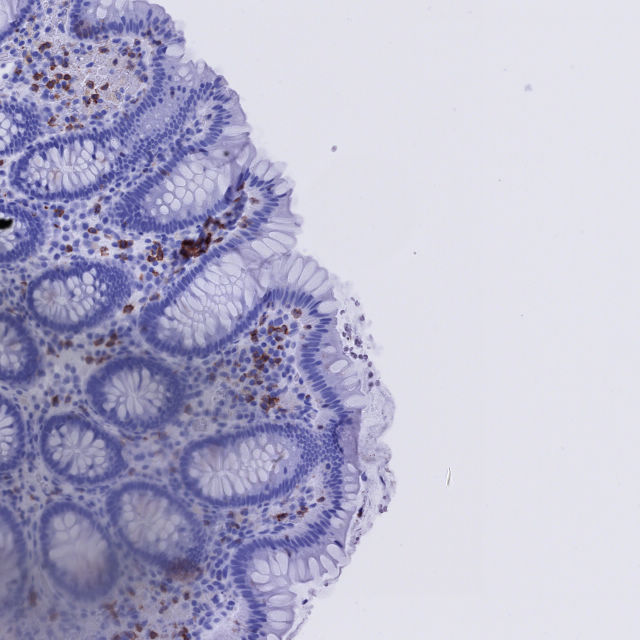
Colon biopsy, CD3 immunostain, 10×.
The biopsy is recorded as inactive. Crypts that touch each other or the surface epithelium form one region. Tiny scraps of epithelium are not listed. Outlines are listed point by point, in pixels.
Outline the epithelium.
38,107 16,100 0,101 0,159 18,152 40,134 44,116
42,0 0,0 0,45 26,22
75,0 69,14 72,37 147,39 154,49 151,80 112,124 29,149 12,170 10,184 18,195 37,200 86,199 120,180 207,111 203,136 190,145 178,140 168,160 114,205 111,218 125,231 175,234 210,221 238,197 251,199 238,230 142,311 138,326 155,350 171,357 205,358 278,309 305,324 298,366 319,406 318,425 251,424 192,441 178,459 186,490 217,509 287,500 319,478 319,504 300,527 254,539 233,556 230,575 239,611 228,629 210,639 289,639 298,605 296,587 345,563 352,524 367,509 360,438 369,397 366,376 341,338 339,301 328,270 295,249 300,225 292,210 293,185 254,144 240,98 228,81 202,59 188,56 183,27 163,7 145,0
0,205 0,265 29,259 45,243 46,223 34,212 15,205
0,311 0,381 12,387 35,388 45,374 37,341 21,318
135,278 109,262 83,260 34,277 23,299 42,327 76,334 97,327 134,293
90,376 86,393 91,405 106,421 126,431 147,433 166,427 190,403 189,386 182,373 151,357 114,359
1,503 0,631 21,610 27,599 30,581 33,577 29,545 21,523
0,393 0,475 5,475 22,462 26,450 26,426 18,407
58,501 39,520 40,565 55,589 74,604 107,603 121,577 117,545 91,510 71,500
44,423 39,435 42,459 64,482 99,485 118,477 127,467 122,444 83,416 67,412
113,490 105,512 117,537 137,560 166,577 187,579 200,571 208,549 208,533 181,496 146,480 130,481
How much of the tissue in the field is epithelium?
About 60%.